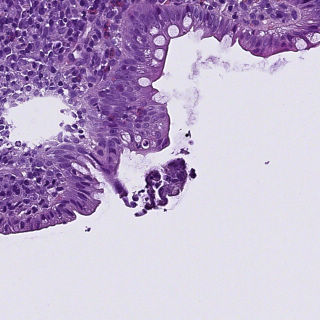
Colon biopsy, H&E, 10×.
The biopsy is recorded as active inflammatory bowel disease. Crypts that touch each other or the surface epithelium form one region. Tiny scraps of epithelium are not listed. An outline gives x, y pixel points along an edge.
Epithelium:
319,0 283,0 300,13 296,25 283,33 262,33 242,20 194,4 143,3 133,8 122,32 118,63 105,84 93,90 88,99 92,143 70,142 54,151 64,175 63,193 40,214 0,214 0,234 39,231 74,221 78,215 88,216 100,204 101,177 112,184 127,206 134,207 138,198 133,195 128,201 128,192 117,174 124,153 146,155 168,147 171,119 153,83 164,74 170,42 200,33 205,39 229,40 264,59 284,52 304,52 319,46
182,158 178,157 172,159 163,167 165,173 165,182 163,184 160,180 161,176 156,169 151,170 146,175 145,187 147,189 146,199 148,202 145,205 145,211 165,205 167,203 167,197 177,195 183,188 188,177 194,178 196,176 193,169 189,172 186,171 186,164
Epithelium makes up about 45% of the tissue, in 2 regions, 1 cut by the border.